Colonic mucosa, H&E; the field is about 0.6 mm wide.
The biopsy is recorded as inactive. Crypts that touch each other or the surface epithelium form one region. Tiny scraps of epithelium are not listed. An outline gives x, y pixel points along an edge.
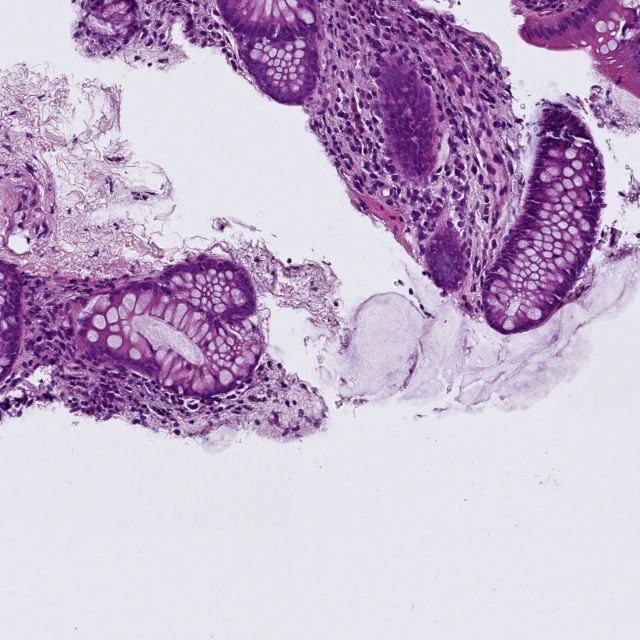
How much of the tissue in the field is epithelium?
About 30%.
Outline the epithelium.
79,22 95,43 111,48 128,43 138,33 142,16 138,0 88,0 86,13
216,0 260,90 285,105 306,101 321,71 323,22 317,0
396,59 379,82 383,125 391,156 405,176 419,182 438,160 437,116 429,89
561,105 538,122 526,196 482,283 483,315 505,336 542,326 563,306 601,223 602,156 586,125
519,30 536,47 587,51 602,75 639,99 639,0 585,0 563,14 529,17
267,346 251,276 226,258 200,255 152,278 89,288 69,306 76,342 90,359 138,371 181,398 204,402 243,388; excluding 136,320 151,318 164,323 174,331 180,333 200,352 201,358 192,361 169,344 156,344 146,335 141,327 136,325
443,226 428,243 425,265 435,285 455,291 463,286 469,270 466,250 458,232
0,258 0,385 13,370 20,353 26,280 16,265